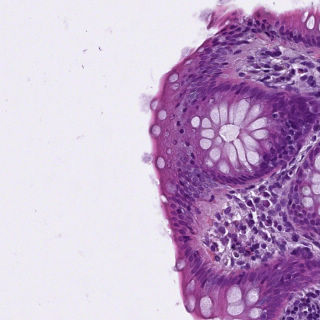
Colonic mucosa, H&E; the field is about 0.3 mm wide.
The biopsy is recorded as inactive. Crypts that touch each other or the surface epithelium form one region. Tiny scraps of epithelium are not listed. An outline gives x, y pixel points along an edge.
Epithelium:
(319, 8) (210, 10) (207, 30) (216, 31) (162, 79) (152, 102) (152, 162) (184, 307) (197, 319) (276, 319) (319, 279) (319, 259) (309, 251) (225, 270) (201, 244) (218, 189) (287, 165) (319, 121) (311, 97) (235, 75) (236, 61) (262, 43) (319, 53)
(319, 142) (308, 153) (287, 193) (288, 214) (299, 230) (319, 236)
Epithelium makes up about 70% of the tissue, in 2 regions, 2 cut by the border.